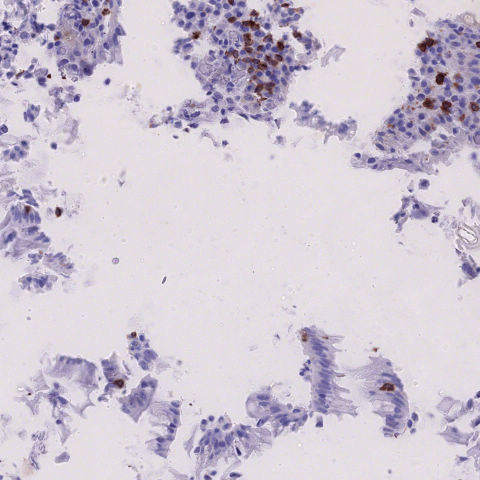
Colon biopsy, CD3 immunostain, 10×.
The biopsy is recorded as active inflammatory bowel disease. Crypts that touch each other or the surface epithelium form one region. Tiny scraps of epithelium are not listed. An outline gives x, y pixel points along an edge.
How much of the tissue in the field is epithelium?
About 20%.
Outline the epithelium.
(123, 0) (112, 0) (107, 17) (109, 31) (90, 53) (89, 57) (93, 62) (110, 63) (121, 57) (121, 48) (117, 40) (126, 33) (118, 21)
(479, 15) (466, 11) (438, 20) (435, 27) (443, 36) (446, 44) (452, 48) (479, 48)
(1, 204) (6, 210) (0, 222) (0, 251) (3, 252) (3, 256) (18, 260) (25, 253) (32, 266) (42, 258) (46, 266) (67, 278) (74, 264) (62, 252) (45, 252) (50, 239) (39, 228) (41, 218) (35, 207) (27, 204) (23, 198) (19, 198) (16, 203) (13, 203) (12, 199)
(57, 277) (52, 274) (51, 275) (47, 274) (39, 275) (37, 273) (34, 275) (29, 274) (19, 279) (19, 281) (22, 283) (20, 287) (21, 289) (27, 289) (29, 291) (34, 287) (36, 293) (43, 292) (51, 288) (52, 283) (57, 279)
(66, 357) (63, 361) (61, 376) (70, 377) (75, 370) (78, 370) (80, 377) (77, 381) (80, 386) (88, 390) (94, 389) (96, 387) (95, 365) (81, 357)
(114, 358) (105, 359) (101, 363) (107, 383) (105, 389) (108, 392) (113, 392) (122, 388) (125, 383) (125, 377)
(145, 378) (129, 394) (118, 399) (119, 407) (135, 422) (144, 413) (148, 416) (151, 428) (146, 447) (154, 455) (166, 459) (181, 426) (182, 403) (177, 399) (159, 399) (158, 382) (154, 378)
(141, 345) (135, 350) (133, 357) (142, 370) (149, 372) (155, 367) (156, 373) (158, 374) (170, 367) (170, 364) (161, 358) (149, 343) (147, 346) (144, 344) (142, 346)
(338, 338) (314, 326) (301, 329) (299, 339) (311, 388) (308, 408) (282, 402) (270, 386) (253, 392) (245, 402) (246, 422) (228, 431) (209, 430) (197, 442) (187, 443) (197, 462) (196, 471) (214, 472) (222, 462) (247, 459) (285, 432) (298, 431) (310, 418) (321, 422) (327, 416) (356, 416) (358, 407) (344, 384) (349, 372) (336, 362)
(375, 356) (352, 372) (361, 381) (359, 394) (371, 404) (373, 413) (382, 420) (383, 435) (393, 438) (405, 426) (409, 412) (408, 399) (391, 362) (384, 357)